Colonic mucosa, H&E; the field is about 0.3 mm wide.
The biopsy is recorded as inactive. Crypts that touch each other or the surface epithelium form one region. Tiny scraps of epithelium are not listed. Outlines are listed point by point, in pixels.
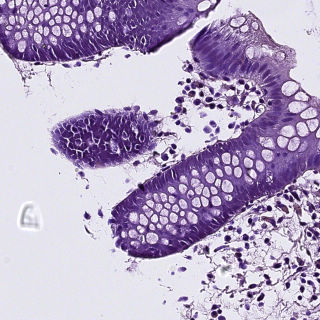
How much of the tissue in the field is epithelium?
About 60%.
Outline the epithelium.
0,43 13,59 36,64 116,47 151,53 207,18 217,0 2,0
53,133 56,147 68,159 101,169 151,149 158,126 148,116 134,112 85,112 65,120
251,12 205,26 191,48 211,76 257,85 265,110 240,135 158,173 114,208 116,242 135,258 180,253 249,203 319,173 319,101 290,75 295,50